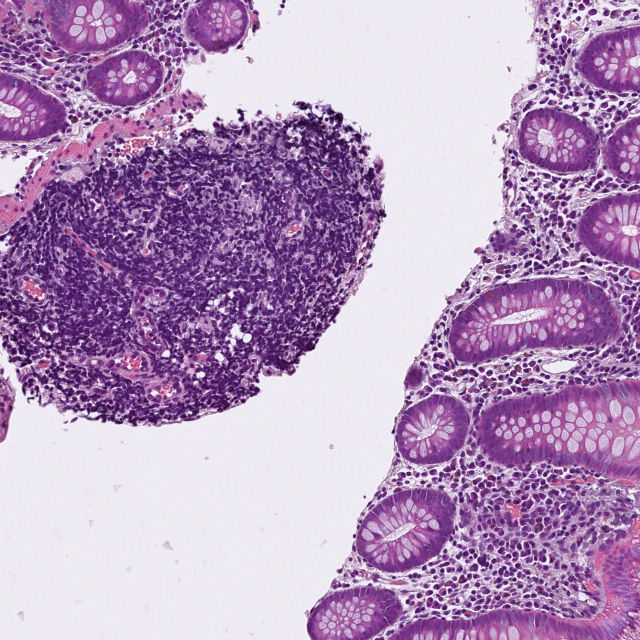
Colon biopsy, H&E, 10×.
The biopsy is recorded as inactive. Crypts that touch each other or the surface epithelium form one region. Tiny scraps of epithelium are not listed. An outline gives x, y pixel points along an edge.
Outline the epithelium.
0,71 1,142 28,143 47,138 63,127 66,114 56,99 29,82
0,0 0,16 11,1 41,6 57,41 77,53 113,48 138,34 148,20 143,8 126,0
155,58 142,51 116,55 89,73 89,88 99,100 117,107 146,101 163,81 163,68
185,23 191,39 204,49 218,53 228,50 247,35 249,17 240,0 203,0 189,13
526,115 517,133 517,144 526,160 560,174 582,172 594,165 599,140 586,121 557,108 540,108
639,26 624,27 594,38 579,59 583,76 595,86 613,93 639,92
639,117 623,125 611,137 604,153 610,170 631,183 639,183
608,196 586,211 578,226 579,238 596,255 639,269 639,193
621,320 608,296 587,282 535,278 474,300 453,322 449,344 457,359 478,364 523,350 605,343 619,333
639,380 505,400 483,414 480,443 508,467 586,467 639,485
446,493 428,488 402,489 373,508 356,535 356,547 363,560 383,572 399,574 439,554 454,528 455,504
457,399 434,394 403,413 396,429 396,443 406,460 420,466 436,465 461,449 469,430 469,417
402,605 391,591 380,587 337,591 311,611 307,630 312,639 370,639 397,620
639,530 625,541 610,538 599,547 606,607 590,621 501,609 472,619 418,620 391,639 639,639
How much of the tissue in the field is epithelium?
About 30%.